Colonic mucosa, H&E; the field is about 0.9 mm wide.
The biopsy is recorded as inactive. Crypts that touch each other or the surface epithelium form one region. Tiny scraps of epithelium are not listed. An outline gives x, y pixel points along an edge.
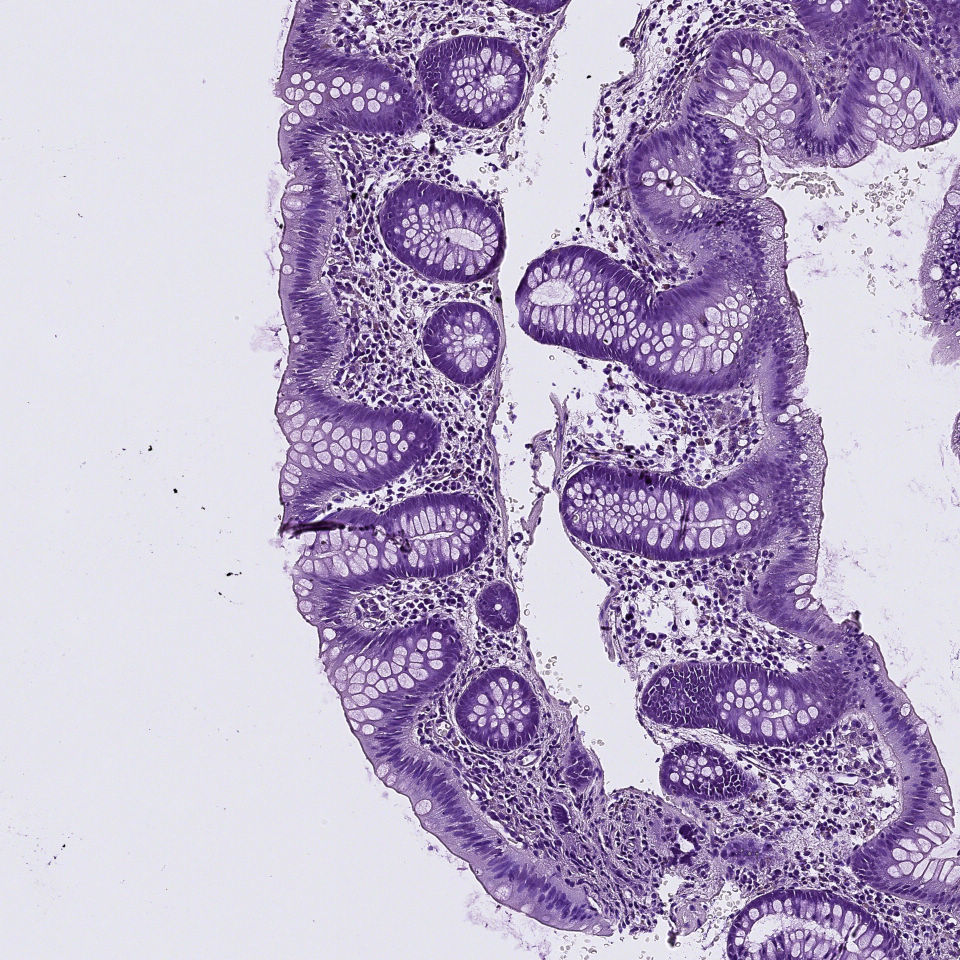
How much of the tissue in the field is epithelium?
About 55%.
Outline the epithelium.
298,0 278,84 288,106 279,124 290,176 280,201 279,292 289,345 275,410 286,421 303,418 278,485 285,531 314,536 293,578 298,609 317,629 329,676 351,674 336,693 383,783 409,798 423,826 495,901 546,926 600,937 610,925 587,898 512,846 451,771 414,743 416,713 459,660 456,629 430,618 368,631 353,618 369,587 441,579 470,566 490,537 488,511 464,493 425,493 382,513 348,507 319,518 333,494 377,490 429,458 442,434 421,411 347,402 329,384 342,335 322,284 335,215 325,142 343,129 403,135 420,108 411,85 388,65 335,49 329,29 342,0
427,47 417,71 436,110 449,121 484,130 502,122 520,105 528,71 514,44 493,36 460,35
501,0 507,5 515,9 534,15 544,15 563,8 572,1 572,0
731,29 691,83 680,120 652,131 628,168 641,215 663,240 706,253 702,272 653,292 601,251 571,245 532,262 514,302 519,325 535,341 621,362 662,390 719,394 758,374 770,441 707,487 656,471 586,466 562,491 562,523 592,546 668,563 780,541 750,605 759,618 817,644 812,665 783,675 753,663 679,662 650,680 642,709 676,730 710,729 773,748 808,743 853,709 867,711 901,766 902,806 853,856 852,870 877,890 959,919 959,862 931,857 954,823 931,733 889,676 878,645 849,621 836,623 811,593 818,556 810,507 818,482 796,395 805,326 787,282 785,211 772,199 757,203 768,183 761,162 748,160 762,137 770,155 838,168 859,162 881,140 903,149 944,141 959,124 959,88 947,96 911,47 880,38 856,56 837,109 822,125 799,64 761,34; excluding 573,292 573,298 568,303 539,304 532,300 534,292 546,283 561,282 566,284
771,0 789,5 817,43 830,52 863,20 869,0
917,0 936,20 952,27 959,34 959,47 959,0
386,198 380,212 383,239 399,260 421,274 463,285 486,278 501,264 506,230 497,212 480,198 419,179 403,183
959,164 934,218 919,277 924,307 918,315 927,322 923,332 937,338 932,360 946,365 959,360
452,302 427,323 422,347 439,372 471,386 495,368 502,352 502,335 496,320 483,307
498,582 480,595 476,602 476,612 487,627 505,632 517,623 521,610 515,592 506,584
498,667 468,687 456,704 455,718 464,735 474,743 509,752 535,738 541,723 541,706 523,677 507,667
573,737 566,756 565,776 570,789 577,794 591,784 595,775 595,767 581,740
659,772 667,794 704,803 745,798 760,788 753,773 717,749 695,741 675,746 663,758
553,804 550,809 550,816 554,826 563,833 569,833 572,828 567,807 562,803
725,849 726,856 738,862 757,862 771,852 768,844 761,844 750,837 738,838
726,939 729,959 909,959 891,930 828,890 763,895 738,913; excluding 778,916 781,921 782,928 780,930 775,929 770,935 766,937 763,942 759,944 759,947 755,952 751,951 750,948 752,943 749,940 748,935 751,932 753,926 766,916